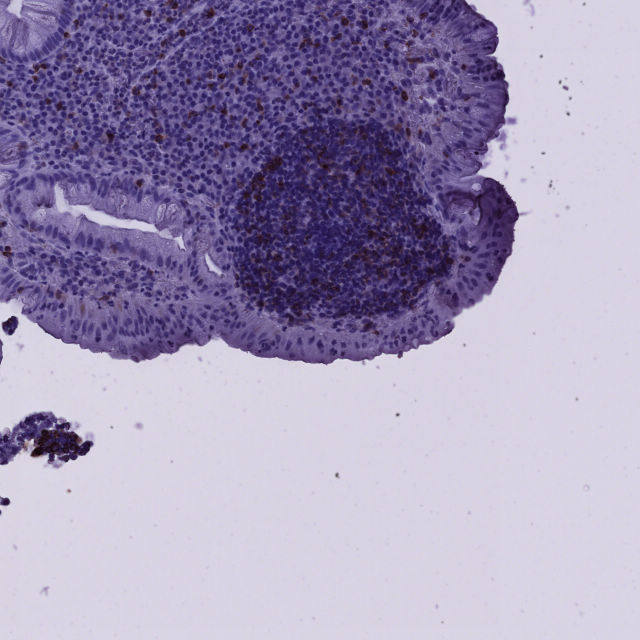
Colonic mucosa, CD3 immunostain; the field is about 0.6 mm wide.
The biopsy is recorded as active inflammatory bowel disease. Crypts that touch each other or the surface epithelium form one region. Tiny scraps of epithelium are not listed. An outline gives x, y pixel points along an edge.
Epithelium:
496,28 463,0 399,0 454,52 454,104 423,170 470,255 417,316 368,333 280,330 239,300 232,247 204,207 132,176 28,174 24,141 2,126 1,204 17,224 50,243 148,265 181,286 170,304 130,292 110,300 77,300 20,278 0,259 0,302 19,302 28,319 67,343 132,360 186,343 222,340 256,356 327,365 384,354 402,358 449,335 453,320 497,283 519,217 504,186 480,174 509,102 505,73 494,57; excluding 54,188 58,186 62,190 64,198 70,205 87,205 96,211 101,211 106,215 119,220 136,220 151,224 155,227 156,231 150,232 142,231 139,229 122,228 114,225 101,225 90,220 82,213 76,217 73,217 67,211 63,213 58,213 55,210
0,0 0,59 31,63 54,52 68,37 75,0
Epithelium makes up about 30% of the tissue, in 2 regions, 2 cut by the border.